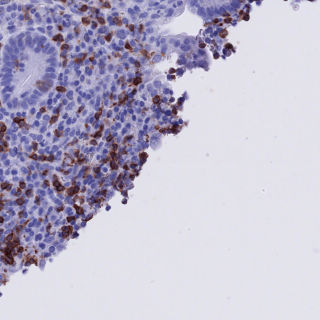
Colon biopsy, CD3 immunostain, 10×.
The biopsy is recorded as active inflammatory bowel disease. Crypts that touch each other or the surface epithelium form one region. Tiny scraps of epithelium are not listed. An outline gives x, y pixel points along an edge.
Epithelium:
(42, 35) (23, 33) (6, 44) (0, 86) (2, 99) (11, 109) (33, 106) (54, 85) (59, 57) (56, 48)
(144, 36) (162, 56) (176, 56) (174, 69) (179, 76) (197, 69) (208, 72) (213, 60) (201, 40) (184, 31) (175, 33) (166, 25) (185, 7) (205, 21) (220, 21) (237, 13) (244, 0) (147, 0) (149, 17) (143, 26)
Epithelium makes up about 15% of the tissue, in 2 regions, 2 cut by the border.